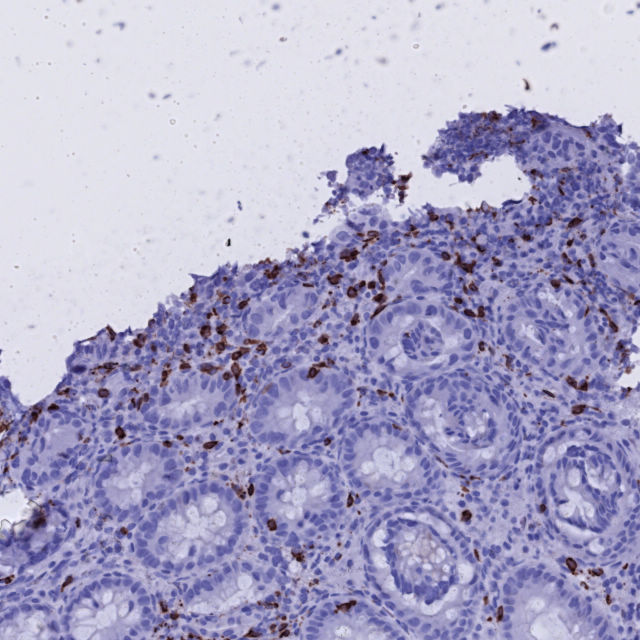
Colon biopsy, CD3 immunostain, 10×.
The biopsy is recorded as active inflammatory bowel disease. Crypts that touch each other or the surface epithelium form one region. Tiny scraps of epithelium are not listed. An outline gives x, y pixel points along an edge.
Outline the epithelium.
419,250 402,251 380,269 380,284 405,300 367,327 368,356 391,376 412,382 404,394 410,428 366,420 340,448 350,485 380,506 445,496 435,456 467,478 503,468 522,445 523,421 510,398 480,374 461,369 479,344 470,324 446,304 457,296 455,272
638,153 625,177 625,189 628,192 629,204 631,208 639,214 639,153
128,337 123,332 115,332 109,328 101,330 95,336 76,342 66,365 79,361 102,363 128,355 131,351
240,389 226,372 193,370 151,388 139,399 138,410 152,426 188,433 232,416
320,293 310,285 279,288 256,305 243,327 244,334 251,341 282,338 316,315 322,301
355,383 318,366 297,368 267,383 251,400 248,429 260,445 294,447 312,441 354,413 359,402
514,296 505,306 503,323 514,355 538,369 582,377 597,366 600,336 592,310 578,290 549,277
64,505 53,502 36,509 25,521 0,528 0,576 24,573 63,548 72,526 72,516
70,412 47,413 36,423 31,449 21,467 20,482 26,493 59,483 77,455 85,429
110,451 92,483 92,497 101,513 123,523 158,504 134,536 135,562 160,575 182,576 234,553 249,528 249,516 230,487 201,481 177,492 184,476 182,462 174,450 158,442 125,443
307,453 279,458 256,477 254,515 273,535 303,541 332,530 345,514 339,474 331,464
383,514 360,542 364,579 417,638 465,638 484,592 469,545 434,507
564,429 537,453 540,513 567,549 610,565 639,538 639,466 608,433 588,426
156,604 135,577 105,576 77,592 59,618 43,603 12,606 0,616 0,639 141,639 153,630
274,571 251,559 237,559 197,577 181,595 188,619 216,629 254,623 273,608 280,594
303,639 407,639 375,608 357,599 325,602 307,620
502,587 500,639 617,639 605,611 543,564 514,569
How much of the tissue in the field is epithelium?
About 45%.